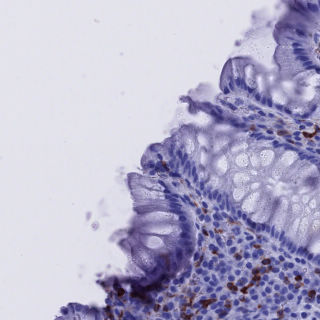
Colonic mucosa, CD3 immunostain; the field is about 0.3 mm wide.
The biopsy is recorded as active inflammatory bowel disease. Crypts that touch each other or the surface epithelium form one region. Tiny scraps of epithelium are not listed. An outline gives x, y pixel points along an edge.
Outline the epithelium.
127,178 134,213 128,281 137,292 152,290 193,253 192,220 169,182 181,176 252,231 319,266 319,157 213,103 193,101 190,114 208,122 184,123 150,146
285,0 273,32 273,67 268,69 248,55 236,56 223,66 218,87 296,120 318,120 319,80 312,100 304,100 307,79 319,74 312,45 319,25 319,0
56,319 103,319 103,314 98,308 93,305 72,303 65,307
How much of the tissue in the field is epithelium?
About 55%.